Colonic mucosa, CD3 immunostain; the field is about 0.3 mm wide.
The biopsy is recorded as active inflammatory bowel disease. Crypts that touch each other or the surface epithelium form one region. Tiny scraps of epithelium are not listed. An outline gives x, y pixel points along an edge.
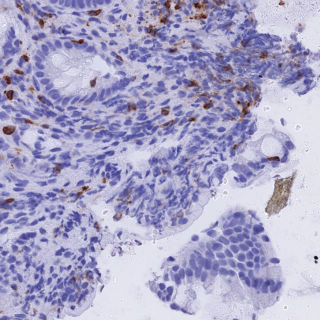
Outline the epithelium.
(9, 0) (0, 0) (0, 67) (20, 48) (18, 13)
(32, 58) (33, 76) (53, 103) (63, 107) (103, 104) (127, 90) (140, 76) (133, 64) (83, 39) (62, 36) (49, 39) (36, 49)
(42, 0) (70, 12) (90, 12) (111, 6) (119, 0)
(257, 213) (238, 206) (222, 217) (218, 227) (194, 235) (174, 258) (161, 264) (162, 273) (149, 284) (151, 292) (172, 311) (184, 315) (196, 314) (199, 287) (212, 295) (220, 286) (225, 302) (246, 303) (255, 310) (273, 306) (282, 295) (285, 278)
(291, 136) (278, 128) (273, 128) (260, 136) (253, 135) (234, 143) (227, 157) (209, 174) (189, 210) (175, 224) (175, 232) (185, 231) (199, 218) (209, 201) (217, 196) (219, 188) (226, 182) (226, 177) (231, 172) (234, 173) (229, 178) (231, 187) (243, 189) (255, 185) (264, 177) (287, 165) (291, 153) (296, 149)
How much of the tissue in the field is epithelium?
About 25%.